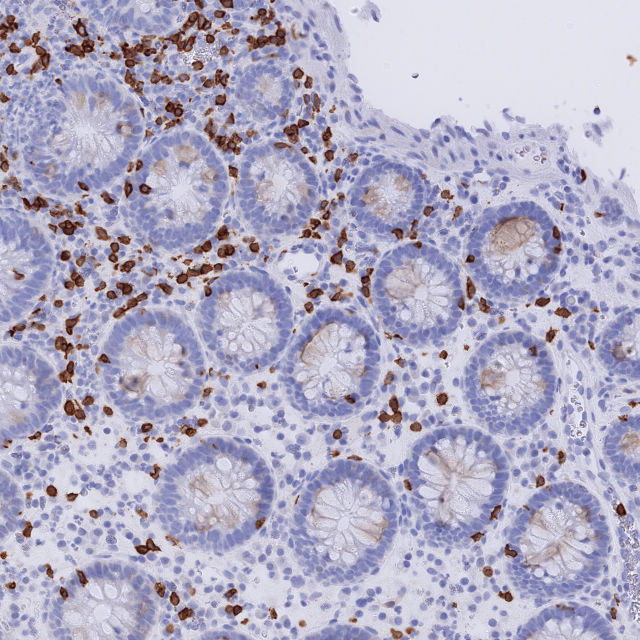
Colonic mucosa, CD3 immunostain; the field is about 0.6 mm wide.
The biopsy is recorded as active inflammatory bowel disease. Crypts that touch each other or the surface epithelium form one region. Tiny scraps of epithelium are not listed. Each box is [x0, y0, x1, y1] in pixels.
Epithelium:
[24, 75, 143, 197]
[81, 0, 179, 41]
[236, 63, 294, 120]
[0, 215, 54, 327]
[125, 131, 229, 252]
[237, 140, 319, 237]
[350, 160, 426, 238]
[373, 242, 465, 348]
[465, 201, 563, 301]
[0, 345, 62, 451]
[99, 310, 206, 421]
[196, 272, 294, 375]
[282, 308, 382, 420]
[463, 331, 557, 439]
[597, 308, 639, 379]
[0, 470, 24, 544]
[153, 437, 275, 554]
[291, 460, 399, 585]
[404, 427, 509, 549]
[504, 481, 611, 602]
[603, 415, 639, 481]
[47, 560, 157, 639]
[305, 625, 380, 639]
[516, 603, 619, 639]
Epithelium makes up about 40% of the tissue, in 24 regions, 9 cut by the border.